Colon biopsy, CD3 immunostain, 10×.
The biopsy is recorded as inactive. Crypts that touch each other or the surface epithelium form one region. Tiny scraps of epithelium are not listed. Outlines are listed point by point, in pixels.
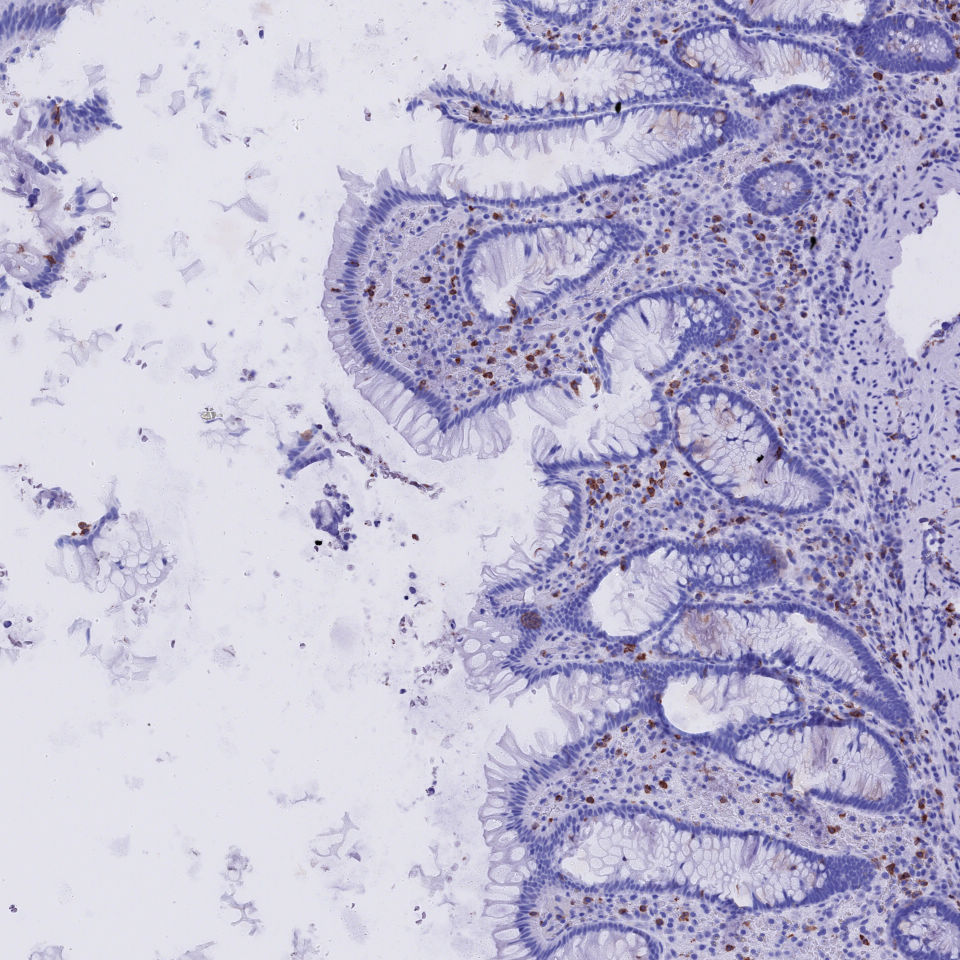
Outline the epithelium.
(100, 89) (81, 103) (37, 98) (20, 111) (11, 135) (0, 137) (0, 179) (11, 183) (5, 191) (25, 201) (25, 208) (37, 220) (42, 236) (40, 247) (27, 241) (0, 242) (0, 319) (7, 315) (2, 306) (7, 294) (13, 291) (9, 278) (48, 299) (63, 279) (68, 260) (84, 242) (87, 230) (104, 223) (105, 215) (113, 211) (113, 198) (102, 183) (83, 182) (75, 188) (66, 210) (74, 222) (89, 215) (91, 224) (79, 223) (64, 229) (52, 223) (61, 200) (53, 181) (66, 171) (54, 149) (66, 144) (86, 144) (115, 125) (109, 97)
(0, 57) (17, 43) (54, 36) (63, 26) (63, 16) (90, 0) (0, 0)
(860, 72) (839, 55) (814, 43) (769, 34) (744, 35) (734, 26) (704, 25) (684, 33) (670, 50) (670, 59) (652, 47) (634, 42) (559, 47) (533, 38) (522, 22) (521, 12) (527, 11) (559, 27) (577, 26) (597, 11) (601, 0) (552, 0) (551, 3) (495, 0) (501, 8) (496, 14) (500, 24) (513, 35) (507, 47) (524, 50) (520, 58) (532, 73) (548, 69) (559, 78) (569, 69) (576, 72) (582, 65) (593, 66) (603, 57) (606, 64) (614, 63) (611, 73) (617, 84) (592, 97) (582, 98) (574, 90) (568, 94) (560, 91) (554, 97) (545, 96) (540, 105) (525, 106) (515, 99) (510, 86) (503, 89) (495, 82) (477, 87) (470, 77) (464, 85) (451, 73) (435, 81) (407, 106) (412, 113) (428, 102) (432, 111) (439, 112) (443, 154) (453, 160) (456, 136) (474, 131) (474, 150) (480, 155) (499, 149) (509, 157) (521, 147) (528, 154) (548, 155) (552, 150) (551, 139) (556, 144) (567, 138) (586, 140) (589, 122) (605, 132) (598, 141) (611, 150) (613, 140) (628, 120) (637, 119) (636, 128) (641, 137) (631, 155) (634, 166) (627, 174) (578, 169) (572, 175) (564, 169) (554, 190) (539, 185) (528, 190) (523, 186) (517, 196) (507, 183) (494, 186) (489, 195) (487, 191) (481, 194) (472, 191) (466, 179) (455, 178) (446, 182) (453, 193) (449, 197) (441, 188) (445, 171) (437, 166) (423, 190) (410, 183) (402, 163) (398, 167) (400, 179) (393, 179) (388, 170) (383, 171) (368, 201) (358, 196) (355, 185) (346, 185) (347, 199) (333, 231) (320, 303) (327, 322) (327, 337) (341, 367) (353, 379) (360, 396) (417, 453) (440, 461) (468, 453) (475, 437) (486, 437) (494, 446) (509, 446) (512, 440) (509, 421) (515, 417) (513, 404) (521, 399) (550, 425) (563, 427) (572, 416) (567, 405) (576, 408) (581, 405) (579, 378) (532, 381) (487, 396) (471, 406) (457, 406) (387, 354) (370, 325) (363, 282) (375, 242) (392, 216) (412, 205) (432, 203) (535, 208) (562, 203) (604, 186) (635, 184) (706, 156) (726, 144) (752, 141) (764, 131) (762, 123) (747, 114) (671, 104) (671, 100) (705, 99) (712, 94) (712, 86) (758, 92) (771, 99) (795, 97) (817, 103) (842, 103) (865, 91); excluding (441, 100) (444, 98) (464, 99) (487, 108) (499, 109) (513, 114) (562, 114) (564, 117) (551, 122) (479, 125) (451, 113); excluding (827, 82) (827, 85) (824, 88) (809, 84) (795, 84) (781, 89) (763, 91) (759, 93) (754, 85) (756, 81) (771, 78) (776, 74) (783, 77) (792, 77) (801, 73) (807, 73) (809, 70) (817, 72) (822, 79)
(713, 0) (753, 28) (837, 37) (890, 73) (949, 71) (959, 61) (955, 40) (939, 23) (911, 13) (889, 15) (887, 0) (857, 0) (864, 8) (856, 22) (844, 15) (852, 0)
(643, 235) (616, 216) (493, 228) (468, 247) (461, 264) (464, 292) (481, 319) (494, 327) (527, 321) (592, 288); excluding (520, 253) (523, 261) (521, 282) (515, 293) (507, 300) (505, 309) (502, 309) (498, 314) (489, 311) (486, 307) (486, 294) (481, 289) (481, 286) (490, 283) (497, 290) (501, 290) (508, 281) (507, 268) (510, 258)
(804, 167) (780, 161) (753, 170) (740, 183) (739, 196) (747, 206) (767, 217) (791, 214) (813, 197) (813, 177)
(702, 286) (640, 294) (598, 329) (593, 352) (604, 390) (616, 392) (616, 370) (627, 351) (652, 386) (631, 411) (637, 430) (617, 424) (600, 439) (597, 424) (586, 451) (566, 449) (549, 430) (536, 428) (531, 457) (546, 494) (533, 554) (520, 553) (521, 567) (504, 562) (484, 570) (482, 591) (458, 631) (470, 688) (493, 699) (523, 681) (507, 697) (513, 702) (544, 686) (567, 726) (563, 742) (549, 752) (543, 740) (538, 751) (502, 741) (512, 763) (491, 757) (484, 768) (486, 800) (478, 819) (490, 851) (488, 886) (516, 890) (484, 900) (483, 916) (495, 920) (493, 959) (659, 959) (651, 935) (620, 922) (545, 938) (540, 909) (557, 892) (677, 896) (739, 916) (808, 907) (876, 879) (875, 864) (858, 855) (819, 853) (761, 830) (688, 821) (636, 803) (587, 805) (547, 826) (536, 822) (532, 809) (540, 794) (629, 721) (654, 718) (678, 743) (723, 755) (790, 789) (801, 768) (812, 778) (825, 773) (821, 783) (801, 789) (807, 799) (885, 815) (911, 793) (899, 753) (864, 722) (820, 714) (795, 723) (805, 709) (801, 689) (772, 666) (780, 662) (829, 684) (895, 729) (915, 729) (908, 699) (857, 634) (802, 603) (692, 602) (699, 593) (745, 593) (782, 577) (784, 555) (761, 537) (667, 537) (607, 564) (554, 602) (495, 601) (540, 584) (575, 548) (584, 503) (572, 472) (640, 462) (668, 440) (735, 505) (782, 517) (819, 517) (831, 505) (824, 473) (791, 453) (742, 394) (704, 385) (669, 408) (662, 379) (690, 355) (733, 343) (741, 329) (738, 313); excluding (563, 860) (577, 855) (578, 851) (581, 850) (581, 861) (588, 865) (589, 869) (594, 875) (602, 877) (604, 880) (602, 882) (594, 882) (590, 884) (584, 881) (579, 874) (573, 874) (562, 866); excluding (663, 699) (671, 683) (685, 684) (693, 678) (695, 683) (689, 694) (696, 698) (701, 705) (711, 701) (710, 713) (723, 713) (732, 703) (736, 702) (739, 704) (741, 715) (739, 717) (731, 713) (713, 730) (688, 732) (678, 728) (670, 721) (666, 715); excluding (534, 653) (545, 640) (564, 632) (624, 645) (636, 645) (658, 632) (660, 636) (656, 650) (663, 660) (568, 662) (552, 667) (539, 667) (534, 660); excluding (614, 569) (625, 583) (621, 592) (616, 595) (616, 600) (633, 601) (636, 598) (635, 588) (647, 591) (645, 602) (651, 607) (651, 611) (646, 616) (642, 630) (612, 635) (602, 627) (602, 622) (595, 616) (591, 598)
(36, 496) (36, 500) (38, 502) (46, 503) (46, 508) (48, 510) (65, 510) (70, 508) (74, 503) (72, 495) (60, 487) (53, 487) (48, 490) (43, 490)
(114, 497) (109, 499) (105, 513) (89, 529) (77, 535) (63, 535) (54, 543) (61, 554) (65, 549) (73, 552) (78, 572) (74, 581) (94, 591) (101, 591) (111, 584) (115, 573) (127, 581) (134, 579) (137, 571) (136, 566) (128, 563) (129, 553) (126, 550) (114, 556) (101, 547) (123, 517) (120, 503)
(313, 429) (298, 433) (293, 443) (279, 446) (286, 458) (286, 464) (280, 473) (286, 480) (293, 481) (300, 471) (309, 466) (327, 465) (331, 467) (333, 465) (334, 455) (328, 448) (319, 451) (312, 449) (311, 445) (316, 436)
(327, 481) (320, 489) (323, 497) (314, 501) (310, 515) (319, 530) (335, 537) (345, 526) (349, 526) (347, 524) (344, 527) (343, 524) (355, 509) (349, 502) (348, 494) (340, 492) (335, 482)
(893, 916) (889, 938) (906, 958) (959, 959) (959, 911) (935, 898) (918, 898)
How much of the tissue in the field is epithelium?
About 50%.